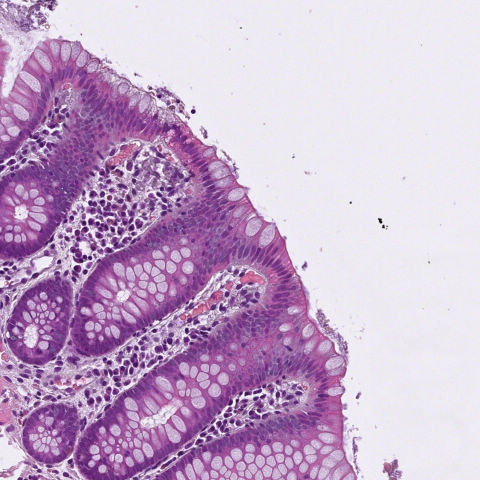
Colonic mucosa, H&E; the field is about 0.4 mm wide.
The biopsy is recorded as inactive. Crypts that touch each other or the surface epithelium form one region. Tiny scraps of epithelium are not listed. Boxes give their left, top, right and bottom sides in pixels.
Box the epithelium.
left=0, top=35, right=358, bottom=479
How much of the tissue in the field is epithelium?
About 65%.